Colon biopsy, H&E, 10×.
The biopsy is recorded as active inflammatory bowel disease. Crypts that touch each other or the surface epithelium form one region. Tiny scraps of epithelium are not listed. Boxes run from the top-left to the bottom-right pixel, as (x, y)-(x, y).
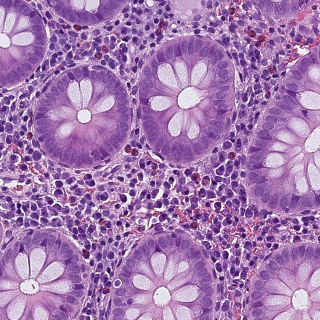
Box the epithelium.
(0, 0)-(47, 87)
(34, 66)-(131, 169)
(46, 0)-(129, 26)
(139, 36)-(234, 163)
(246, 39)-(319, 213)
(249, 0)-(319, 18)
(0, 231)-(85, 319)
(112, 233)-(214, 319)
(250, 244)-(319, 319)
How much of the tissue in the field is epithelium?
About 50%.